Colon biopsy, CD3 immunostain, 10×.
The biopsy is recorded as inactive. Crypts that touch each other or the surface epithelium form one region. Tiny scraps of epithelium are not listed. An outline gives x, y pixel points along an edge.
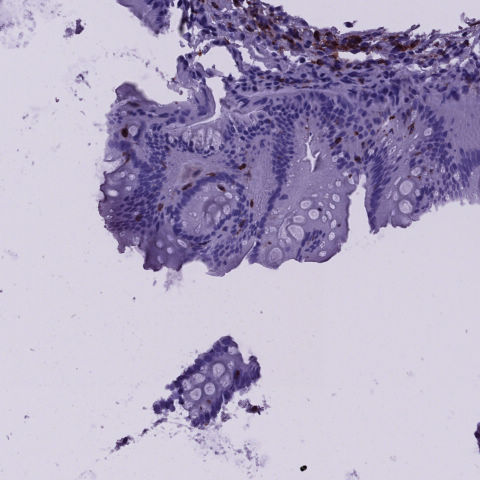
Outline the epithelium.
107,116 99,212 119,252 136,249 156,272 327,262 347,240 362,175 375,234 434,205 479,203 479,97 416,97 375,123 342,94 232,90 236,108 206,122 205,78 222,74 190,65 191,52 166,82 186,99 160,103 127,82; excluding 214,167 214,169 209,173 185,185 179,192 171,191 171,189 181,178 183,170 189,164 197,161 202,161
116,0 155,35 168,28 170,15 165,0
256,358 251,356 248,362 238,344 224,337 165,386 171,394 154,402 153,412 161,414 161,419 166,421 167,413 175,410 176,402 196,427 210,424 237,393 246,391 258,379 260,368
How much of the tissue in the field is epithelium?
About 65%.